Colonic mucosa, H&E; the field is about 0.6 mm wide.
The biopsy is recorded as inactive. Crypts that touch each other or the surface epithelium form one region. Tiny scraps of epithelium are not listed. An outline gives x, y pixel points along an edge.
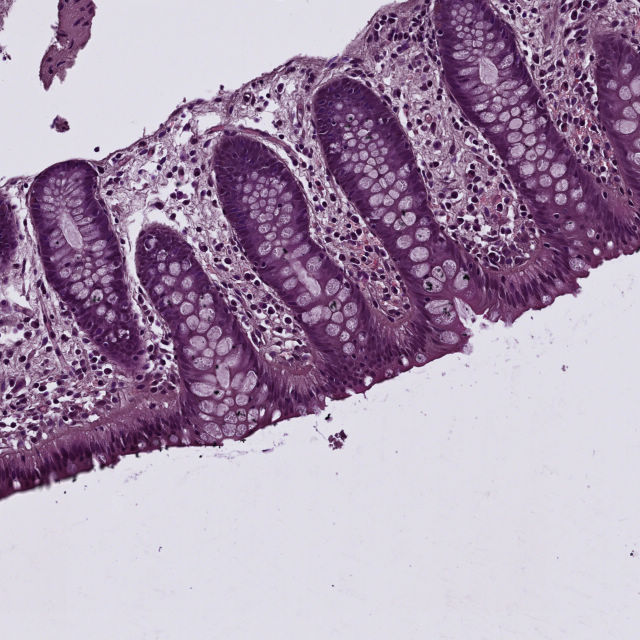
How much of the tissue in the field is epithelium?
About 55%.
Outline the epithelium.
639,54 615,32 593,37 599,118 630,190 624,202 605,197 581,167 515,31 489,1 436,0 447,88 495,148 539,232 526,264 509,272 482,267 443,230 409,139 374,92 346,77 322,86 313,101 321,151 402,276 411,309 398,320 374,310 312,238 304,191 285,161 255,139 224,137 212,162 218,198 258,275 306,334 312,361 258,352 187,241 167,226 147,226 136,270 169,327 179,390 148,392 98,421 1,453 0,500 129,455 239,442 463,351 470,339 464,308 510,323 576,291 604,262 638,251
0,191 1,277 9,272 18,246 18,229 13,209 6,196
56,163 37,177 29,193 45,276 89,339 124,372 135,374 144,360 127,266 109,214 97,198 95,172 79,159